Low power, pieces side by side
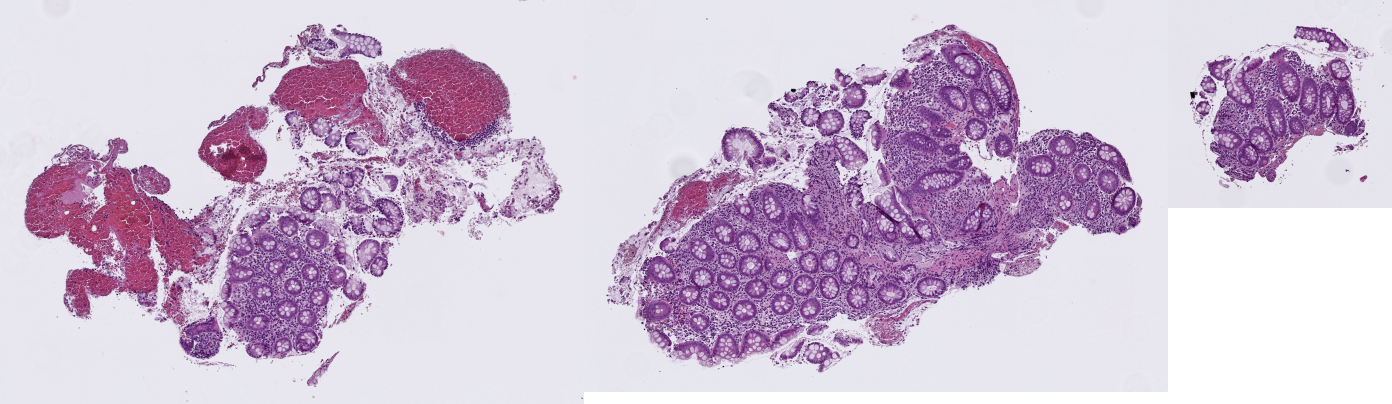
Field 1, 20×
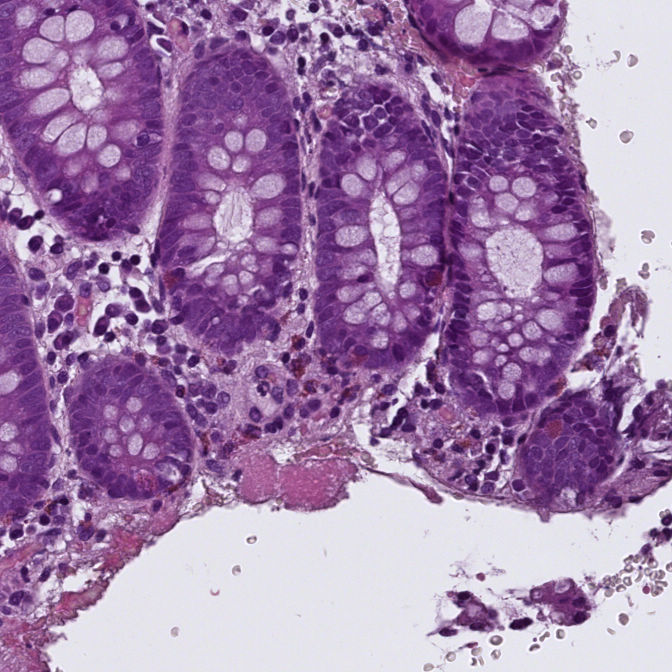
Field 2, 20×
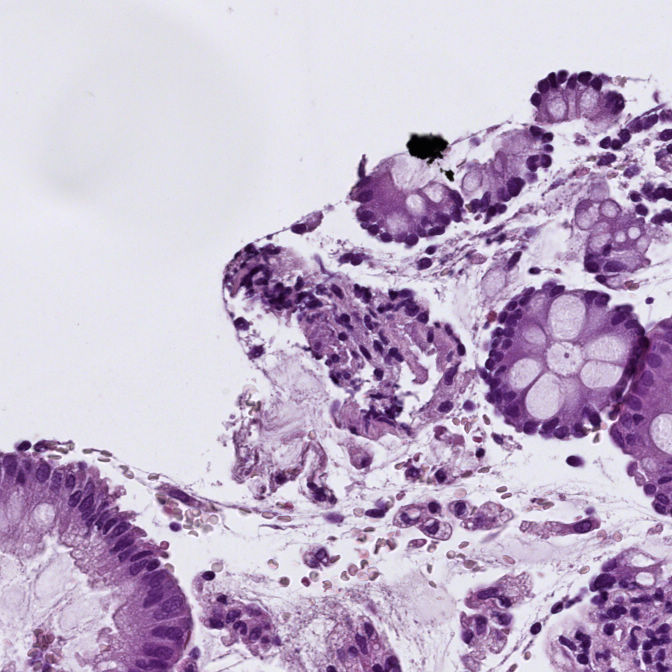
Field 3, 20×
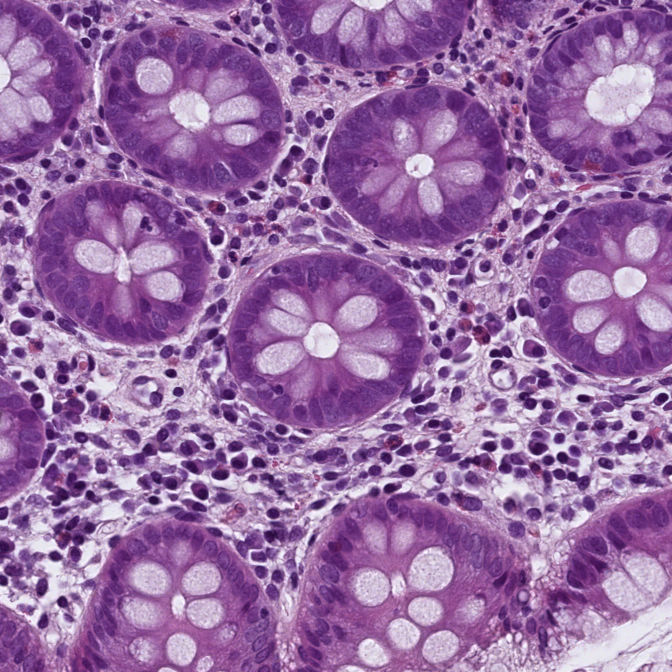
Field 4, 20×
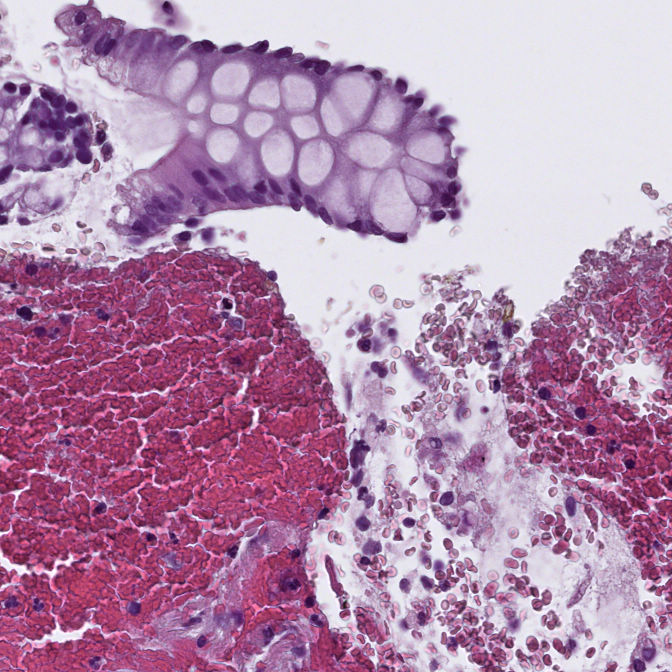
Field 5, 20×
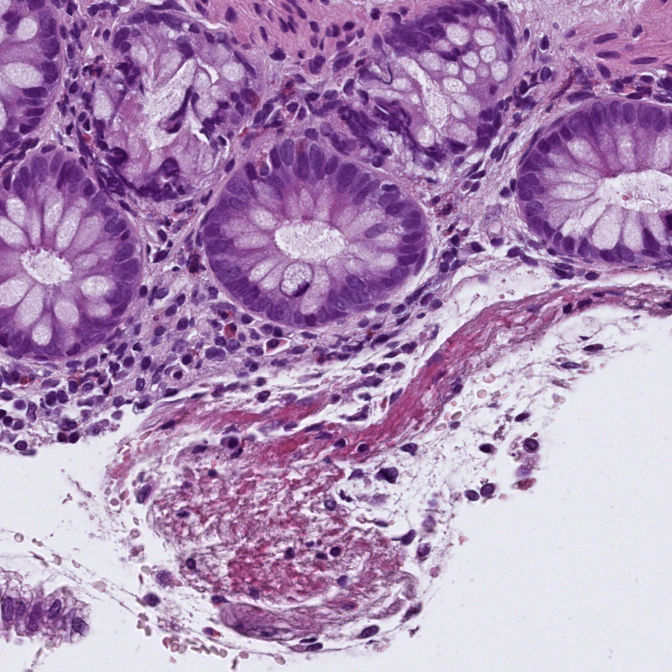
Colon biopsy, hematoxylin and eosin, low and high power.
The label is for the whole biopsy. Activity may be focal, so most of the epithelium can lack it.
Colonic mucosa without active inflammation.